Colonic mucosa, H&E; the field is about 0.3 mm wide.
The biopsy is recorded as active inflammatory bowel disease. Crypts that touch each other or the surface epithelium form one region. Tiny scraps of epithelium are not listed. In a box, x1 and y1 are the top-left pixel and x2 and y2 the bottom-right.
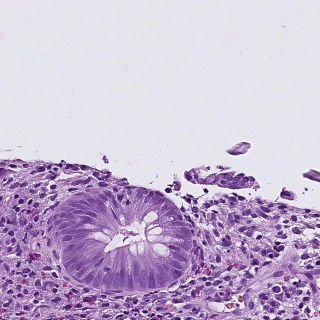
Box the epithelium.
x1=51 y1=186 x2=194 y2=293
x1=184 y1=168 x2=259 y2=191
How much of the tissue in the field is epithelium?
About 25%.